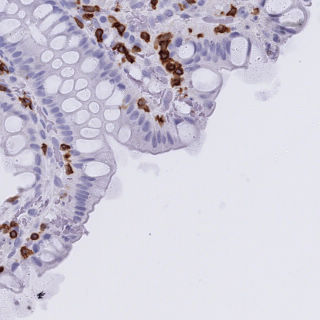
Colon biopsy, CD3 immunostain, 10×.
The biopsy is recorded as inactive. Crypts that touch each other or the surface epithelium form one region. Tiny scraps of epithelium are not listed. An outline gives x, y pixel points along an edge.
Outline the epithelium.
0,95 0,154 15,176 25,174 33,176 33,180 29,184 19,185 16,188 16,193 6,198 0,205 0,219 2,219 17,205 29,201 42,192 45,160 44,146 32,117 18,105
0,312 5,293 22,295 33,275 43,278 88,233 90,214 116,177 111,141 153,156 198,144 225,74 248,71 255,56 275,63 307,26 312,0 253,0 262,17 256,33 159,36 154,48 176,93 165,113 153,110 59,0 0,0 0,51 51,118 72,174 68,201 0,267
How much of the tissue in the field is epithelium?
About 65%.